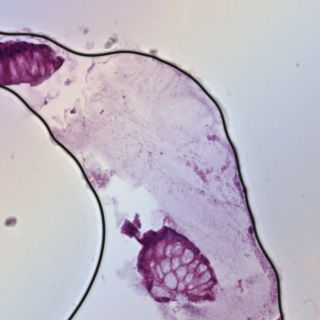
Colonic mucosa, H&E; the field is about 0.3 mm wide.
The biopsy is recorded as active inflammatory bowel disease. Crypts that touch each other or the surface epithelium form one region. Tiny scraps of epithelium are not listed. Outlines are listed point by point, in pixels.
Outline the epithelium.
0,44 0,86 38,85 62,65 60,57 43,44
149,232 138,257 138,270 148,294 163,305 179,297 196,304 212,301 219,283 199,248 170,227
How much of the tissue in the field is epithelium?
About 10%.